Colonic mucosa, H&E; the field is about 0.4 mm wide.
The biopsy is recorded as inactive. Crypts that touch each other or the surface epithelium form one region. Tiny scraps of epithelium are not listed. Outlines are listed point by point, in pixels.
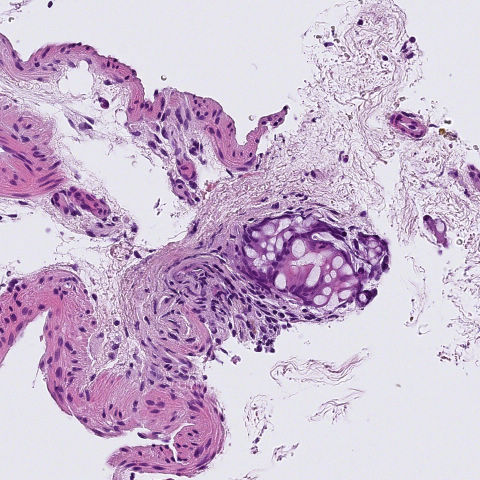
Epithelium:
(231, 246) (232, 261) (247, 279) (322, 312) (365, 307) (376, 294) (371, 284) (391, 260) (387, 242) (376, 234) (292, 212) (247, 226)
(425, 216) (423, 218) (424, 226) (436, 240) (436, 244) (439, 247) (448, 248) (450, 243) (447, 236) (448, 227) (445, 221) (439, 217) (434, 218) (431, 216)
Epithelium makes up about 10% of the tissue, in 2 regions.